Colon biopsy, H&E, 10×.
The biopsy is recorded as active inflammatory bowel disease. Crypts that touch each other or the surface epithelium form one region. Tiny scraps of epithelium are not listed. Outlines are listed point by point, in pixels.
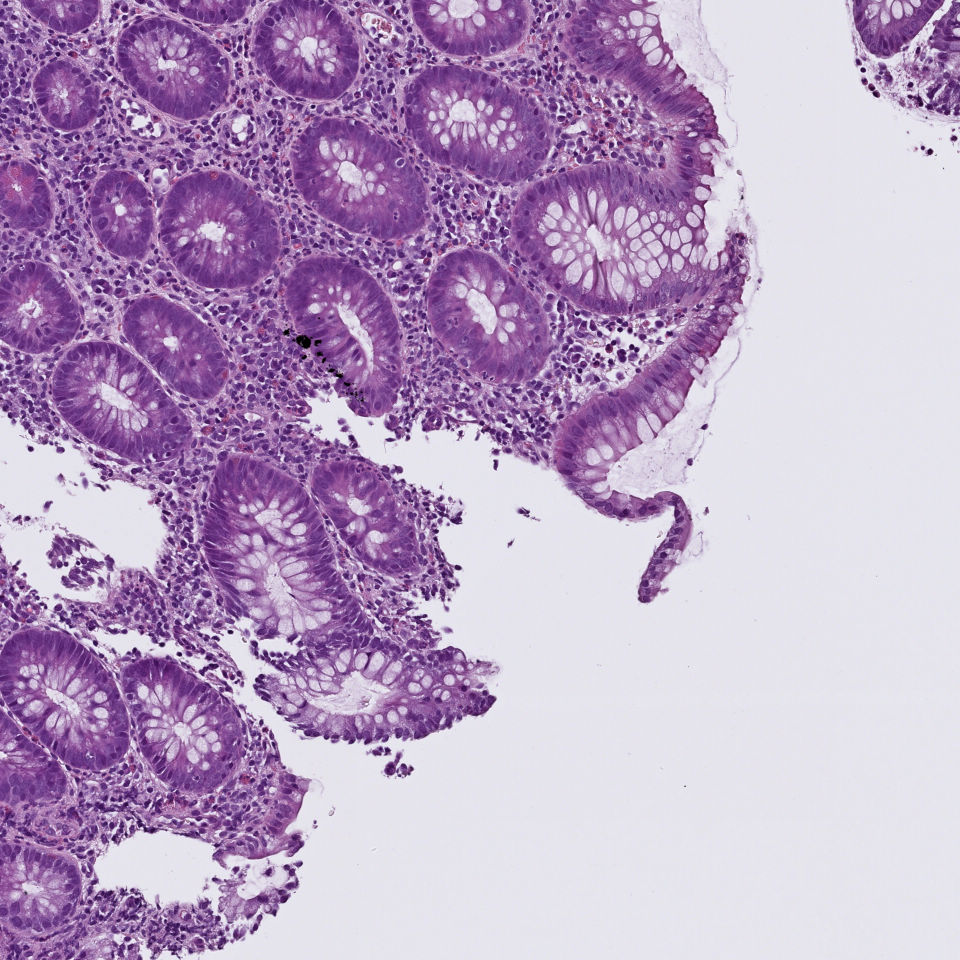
Epithelium:
(22, 0) (40, 22) (67, 34) (90, 26) (100, 9) (100, 0)
(54, 61) (34, 81) (34, 96) (47, 121) (59, 129) (84, 128) (97, 115) (100, 92) (87, 72) (69, 60)
(121, 36) (117, 60) (122, 75) (161, 112) (188, 121) (214, 113) (225, 102) (232, 76) (229, 61) (198, 32) (173, 19) (155, 17) (137, 22)
(161, 0) (183, 16) (211, 25) (230, 24) (244, 16) (250, 0)
(272, 4) (256, 24) (252, 56) (258, 67) (292, 95) (313, 100) (340, 96) (355, 79) (361, 52) (342, 14) (322, 0)
(291, 149) (295, 184) (319, 214) (384, 240) (409, 236) (425, 224) (427, 189) (389, 140) (360, 122) (341, 119) (314, 123)
(405, 90) (405, 123) (422, 152) (439, 164) (514, 184) (532, 176) (547, 158) (552, 137) (543, 111) (492, 74) (435, 66); excluding (472, 105) (475, 114) (475, 119) (473, 121) (458, 119) (452, 120) (450, 123) (448, 122) (451, 115) (451, 109) (456, 103) (467, 101)
(411, 0) (413, 18) (427, 40) (455, 57) (493, 56) (514, 47) (529, 19) (525, 0) (471, 0) (473, 11) (464, 17) (451, 14) (452, 0)
(582, 0) (564, 46) (585, 72) (620, 83) (674, 127) (670, 163) (663, 172) (599, 162) (542, 180) (521, 196) (512, 236) (550, 287) (596, 313) (699, 304) (678, 338) (626, 386) (578, 405) (554, 447) (568, 488) (603, 515) (639, 521) (672, 511) (639, 586) (649, 603) (687, 547) (692, 515) (674, 493) (637, 497) (614, 489) (608, 475) (642, 444) (641, 422) (656, 436) (682, 411) (742, 305) (748, 240) (733, 232) (709, 256) (705, 205) (722, 137) (712, 105) (663, 37) (657, 0)
(854, 24) (867, 50) (885, 59) (910, 43) (946, 0) (853, 0)
(959, 2) (936, 24) (932, 37) (937, 67) (928, 99) (945, 113) (959, 113)
(3, 163) (0, 166) (2, 212) (13, 225) (33, 231) (46, 227) (53, 216) (54, 205) (41, 172) (20, 159)
(113, 170) (98, 182) (91, 195) (90, 217) (97, 237) (108, 250) (135, 259) (149, 249) (155, 227) (154, 207) (141, 181) (125, 171)
(179, 180) (160, 224) (163, 248) (177, 269) (211, 288) (231, 290) (263, 278) (281, 247) (267, 203) (246, 182) (219, 171)
(445, 257) (427, 289) (435, 334) (485, 380) (533, 378) (552, 349) (537, 298) (484, 252) (464, 249); excluding (472, 290) (483, 295) (494, 308) (496, 320) (494, 329) (490, 333) (487, 332) (479, 315) (469, 304)
(35, 262) (15, 267) (0, 281) (0, 339) (39, 354) (68, 342) (81, 318) (66, 285) (50, 267)
(73, 348) (54, 374) (53, 402) (87, 440) (135, 462) (173, 459) (190, 445) (189, 419) (136, 357) (113, 342)
(137, 300) (123, 320) (130, 343) (179, 392) (197, 400) (213, 398) (229, 374) (220, 339) (181, 306) (159, 296)
(305, 260) (286, 280) (286, 304) (315, 359) (336, 378) (353, 412) (377, 417) (390, 411) (403, 378) (402, 339) (391, 301) (371, 275) (333, 256); excluding (341, 310) (350, 316) (355, 316) (358, 319) (359, 325) (366, 333) (368, 342) (372, 348) (372, 356) (370, 358) (358, 338) (351, 333) (349, 326) (344, 322) (340, 315)
(219, 466) (201, 542) (227, 612) (297, 648) (257, 678) (280, 715) (311, 737) (419, 740) (491, 708) (480, 665) (461, 650) (418, 654) (376, 633) (301, 485) (246, 456); excluding (387, 690) (379, 696) (368, 712) (334, 713) (315, 704) (315, 701) (320, 698) (337, 694) (346, 680) (355, 672) (369, 683)
(319, 467) (313, 475) (313, 490) (353, 554) (393, 577) (418, 573) (422, 556) (416, 532) (388, 486) (363, 465) (330, 462)
(5, 645) (0, 657) (5, 702) (70, 765) (97, 771) (117, 763) (129, 748) (132, 727) (156, 776) (174, 789) (210, 792) (239, 765) (238, 712) (174, 661) (150, 657) (130, 665) (122, 675) (122, 699) (101, 663) (67, 634) (32, 628)
(0, 708) (0, 802) (15, 805) (59, 799) (66, 792) (68, 781) (58, 762) (34, 744)
(0, 844) (0, 920) (34, 934) (61, 926) (74, 912) (83, 890) (74, 860) (35, 846)
(307, 781) (294, 774) (283, 773) (265, 818) (251, 833) (229, 844) (226, 852) (231, 856) (257, 860) (281, 852) (294, 855) (303, 847) (299, 835) (289, 833) (287, 829) (302, 808) (308, 792)
Epithelium makes up about 50% of the tissue, in 25 regions, 12 cut by the border.